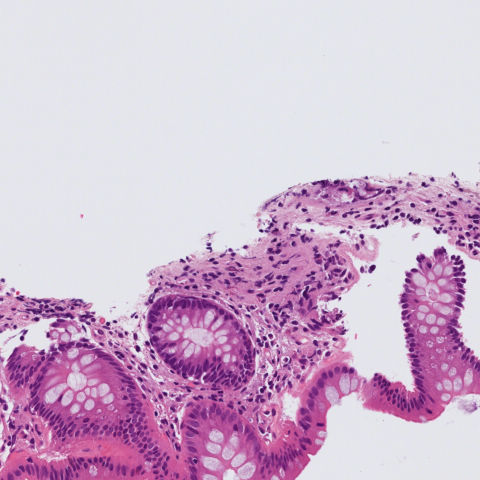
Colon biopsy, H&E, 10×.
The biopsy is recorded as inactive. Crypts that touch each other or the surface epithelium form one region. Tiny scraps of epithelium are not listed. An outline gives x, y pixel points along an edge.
Epithelium:
465,265 438,248 419,257 406,274 400,306 411,389 378,373 367,378 340,360 332,361 303,389 296,419 272,444 237,412 197,400 182,419 182,447 177,453 160,433 152,405 128,370 111,354 78,338 82,328 77,322 57,319 46,331 52,340 49,348 14,347 2,379 11,395 25,398 28,411 48,426 51,449 66,457 49,460 24,450 5,466 0,479 224,479 229,470 238,473 244,468 251,473 240,479 296,479 325,440 328,411 352,393 369,409 410,422 432,420 457,398 479,395 479,358 460,331
153,305 146,323 149,340 175,374 227,392 237,392 250,381 257,354 248,332 233,314 213,301 170,295
Epithelium makes up about 45% of the tissue, in 2 regions, 1 cut by the border.